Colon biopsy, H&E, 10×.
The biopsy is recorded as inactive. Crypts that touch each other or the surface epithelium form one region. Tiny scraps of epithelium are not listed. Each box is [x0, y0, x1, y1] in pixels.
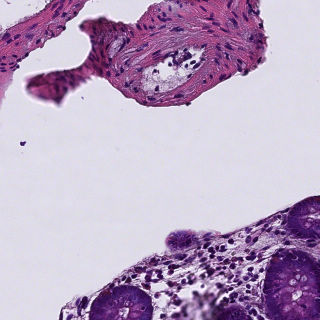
Epithelium:
[263, 249, 319, 319]
[284, 195, 319, 241]
[89, 285, 154, 319]
Epithelium makes up about 15% of the tissue, in 3 regions, 3 cut by the border.